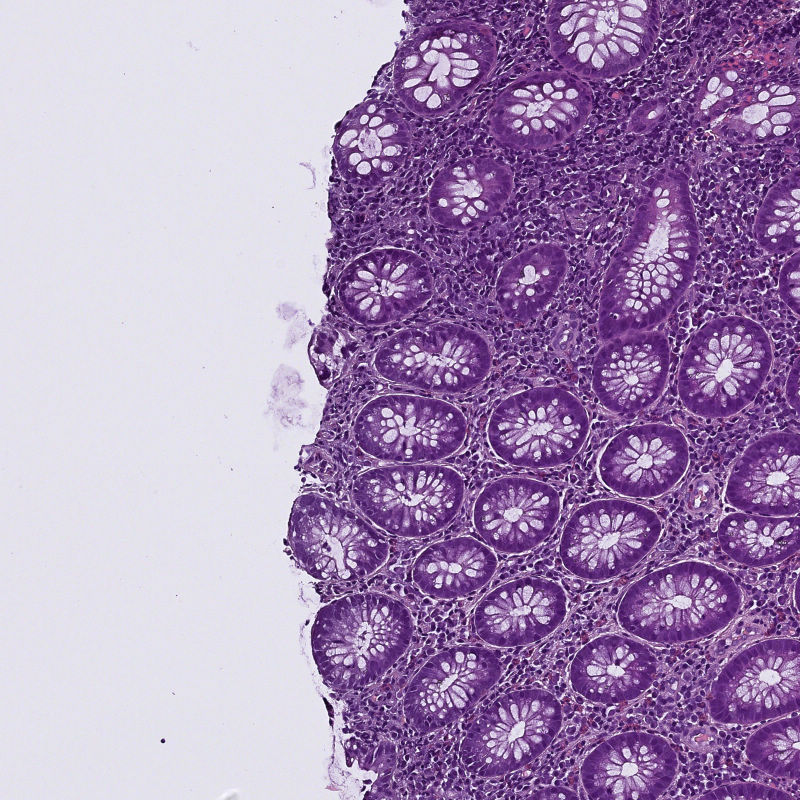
Colonic mucosa, H&E; the field is about 0.7 mm wide.
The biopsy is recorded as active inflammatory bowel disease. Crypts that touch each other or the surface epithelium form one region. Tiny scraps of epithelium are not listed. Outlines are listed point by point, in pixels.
Epithelium makes up about 50% of the tissue, in 35 regions, 11 cut by the border.
Epithelium:
(382, 98) (368, 99) (349, 111) (336, 127) (332, 146) (342, 175) (364, 188) (394, 175) (411, 149) (407, 125)
(493, 30) (472, 18) (454, 16) (415, 35) (394, 59) (397, 95) (407, 107) (428, 117) (454, 108) (493, 69) (498, 46)
(589, 90) (564, 72) (523, 77) (496, 101) (490, 115) (493, 131) (501, 141) (522, 148) (558, 143) (586, 120) (592, 99)
(547, 26) (554, 54) (590, 79) (640, 65) (659, 31) (658, 0) (554, 0)
(664, 98) (647, 101) (631, 117) (629, 129) (635, 133) (642, 133) (662, 124) (672, 112)
(680, 101) (682, 118) (693, 127) (721, 118) (713, 131) (729, 142) (775, 144) (799, 130) (799, 70) (789, 63) (726, 57)
(419, 257) (405, 250) (383, 249) (353, 262) (338, 285) (346, 312) (362, 324) (376, 326) (407, 315) (423, 304) (432, 292) (433, 281)
(501, 163) (487, 157) (449, 162) (430, 191) (429, 207) (434, 219) (449, 229) (468, 230) (493, 217) (510, 195) (513, 184)
(553, 245) (526, 251) (501, 271) (496, 283) (496, 296) (509, 319) (520, 324) (539, 315) (554, 296) (565, 275) (567, 261) (563, 252)
(678, 170) (663, 169) (642, 185) (632, 227) (604, 280) (599, 329) (607, 344) (593, 365) (593, 387) (608, 409) (624, 416) (650, 406) (666, 385) (668, 343) (646, 329) (677, 305) (697, 261) (701, 237) (688, 179)
(799, 168) (769, 194) (755, 226) (757, 240) (764, 249) (772, 253) (794, 253) (783, 267) (779, 290) (786, 304) (798, 315)
(335, 331) (325, 331) (317, 335) (317, 341) (314, 350) (318, 354) (329, 355) (333, 352) (334, 342) (338, 337) (338, 334)
(492, 358) (478, 333) (461, 325) (442, 323) (428, 329) (402, 331) (381, 348) (375, 365) (390, 380) (435, 393) (457, 394) (482, 381)
(749, 319) (716, 319) (693, 337) (683, 356) (678, 386) (686, 406) (710, 418) (734, 414) (754, 398) (764, 383) (773, 359) (771, 344) (762, 328)
(799, 356) (792, 367) (792, 371) (789, 375) (787, 382) (787, 396) (791, 404) (798, 412) (799, 412)
(295, 502) (289, 538) (296, 557) (316, 579) (352, 582) (386, 559) (389, 549) (380, 534) (348, 508) (318, 494)
(382, 396) (357, 417) (354, 435) (366, 452) (395, 464) (364, 474) (355, 484) (353, 498) (389, 533) (425, 536) (452, 520) (464, 496) (463, 483) (454, 471) (427, 462) (455, 451) (467, 425) (461, 413) (443, 401)
(523, 477) (505, 478) (490, 485) (474, 509) (474, 521) (480, 534) (493, 547) (506, 553) (517, 554) (542, 542) (552, 531) (560, 511) (554, 489)
(559, 388) (526, 391) (495, 410) (489, 438) (500, 456) (534, 469) (554, 467) (574, 456) (585, 441) (589, 421) (579, 402)
(653, 512) (620, 499) (583, 506) (562, 536) (560, 556) (564, 564) (591, 581) (626, 572) (653, 548) (660, 535) (661, 525)
(683, 436) (673, 427) (661, 424) (625, 431) (609, 445) (600, 461) (603, 480) (617, 492) (637, 498) (664, 493) (686, 469) (689, 453)
(796, 433) (764, 437) (746, 452) (731, 473) (726, 495) (741, 512) (722, 521) (718, 541) (723, 550) (740, 563) (755, 568) (768, 566) (799, 550) (799, 435)
(400, 602) (378, 593) (355, 594) (319, 611) (311, 630) (312, 655) (334, 689) (363, 687) (405, 652) (414, 626)
(494, 554) (471, 538) (447, 540) (427, 549) (416, 560) (412, 573) (420, 588) (430, 595) (457, 598) (472, 593) (491, 579) (497, 565)
(562, 589) (551, 581) (532, 577) (506, 584) (480, 603) (475, 614) (476, 627) (484, 640) (502, 647) (537, 641) (563, 620) (567, 600)
(603, 636) (577, 654) (570, 669) (570, 680) (574, 689) (592, 702) (622, 704) (650, 686) (657, 663) (650, 651) (638, 642) (620, 636)
(741, 595) (725, 573) (699, 562) (685, 562) (636, 583) (625, 594) (619, 618) (623, 627) (654, 643) (675, 644) (725, 627) (735, 617)
(799, 642) (766, 640) (737, 655) (713, 684) (709, 696) (713, 717) (725, 724) (746, 725) (799, 709)
(343, 741) (341, 746) (347, 766) (357, 763) (361, 769) (376, 776) (365, 799) (397, 799) (393, 774) (398, 756) (394, 746) (388, 742) (368, 743) (354, 736)
(492, 651) (459, 645) (432, 658) (405, 693) (404, 709) (414, 725) (432, 732) (472, 709) (501, 674) (501, 665)
(559, 703) (539, 689) (500, 698) (470, 725) (461, 748) (469, 770) (492, 778) (528, 765) (557, 735) (562, 724)
(674, 751) (662, 738) (643, 732) (615, 736) (586, 759) (583, 784) (592, 799) (657, 799) (674, 780) (678, 765)
(799, 716) (766, 726) (750, 739) (747, 755) (757, 767) (774, 776) (799, 779)
(525, 799) (578, 799) (572, 791) (562, 786) (551, 786) (537, 790)
(701, 799) (794, 799) (782, 791) (757, 783) (728, 784)